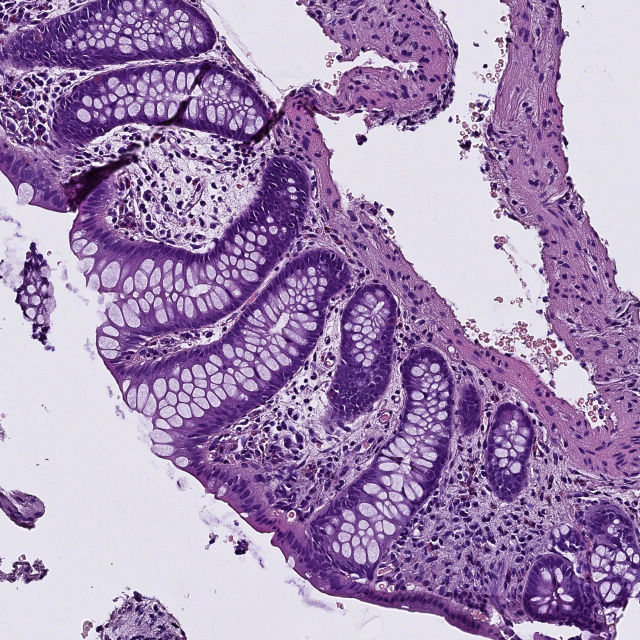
Colonic mucosa, H&E; the field is about 0.6 mm wide.
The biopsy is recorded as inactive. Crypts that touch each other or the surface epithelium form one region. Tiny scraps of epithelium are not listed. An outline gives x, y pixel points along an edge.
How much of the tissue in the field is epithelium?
About 40%.
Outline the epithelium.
0,42 0,68 155,61 96,75 60,101 53,133 68,150 120,126 189,129 249,144 274,124 246,81 210,61 182,61 208,52 217,39 210,18 183,0 92,1
0,134 0,171 15,191 28,187 32,205 75,214 69,247 91,262 90,275 118,267 115,283 100,289 115,296 121,322 109,317 97,329 97,352 126,404 169,438 167,458 256,532 270,534 295,571 324,594 431,614 469,634 508,639 497,626 433,594 372,586 392,544 408,533 437,486 454,426 469,436 483,418 479,389 466,382 458,391 437,351 420,348 404,363 404,402 391,437 306,526 277,513 249,473 210,457 212,438 280,391 316,347 328,307 351,277 339,252 317,248 289,262 219,340 160,361 135,360 147,339 215,324 260,288 306,221 312,191 302,165 274,157 254,197 214,247 192,252 128,240 110,226 112,166 59,184 38,159
33,269 23,275 23,283 17,292 17,300 25,315 37,322 46,312 51,295 50,283 45,273 39,269
381,282 360,288 342,312 340,362 322,419 327,428 342,428 367,413 389,387 399,308
505,403 495,412 484,450 485,475 499,499 512,501 528,484 537,433 522,406
607,499 586,500 574,514 576,529 560,524 542,542 545,556 526,583 526,613 535,621 580,631 566,639 609,639 604,612 624,607 632,597 639,600 636,530